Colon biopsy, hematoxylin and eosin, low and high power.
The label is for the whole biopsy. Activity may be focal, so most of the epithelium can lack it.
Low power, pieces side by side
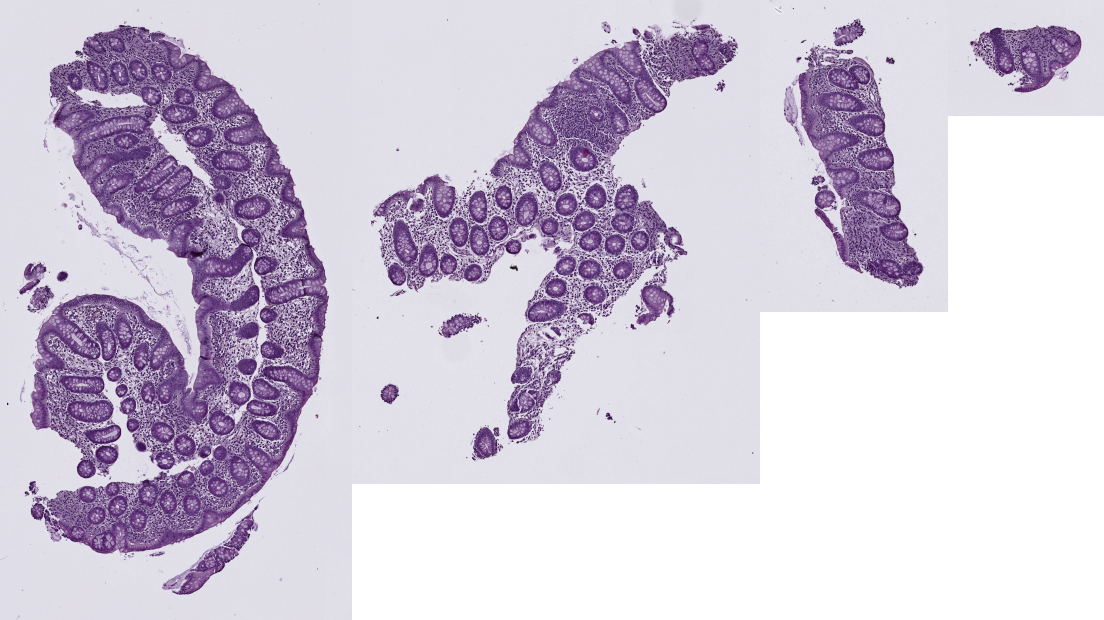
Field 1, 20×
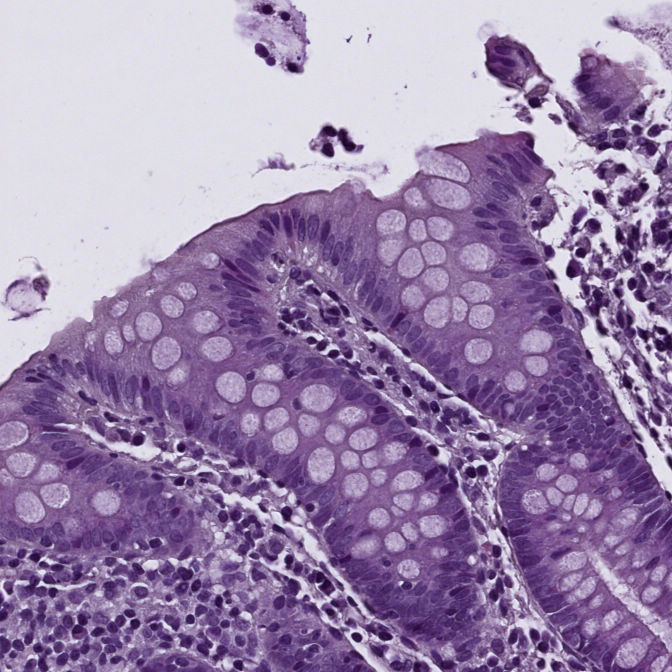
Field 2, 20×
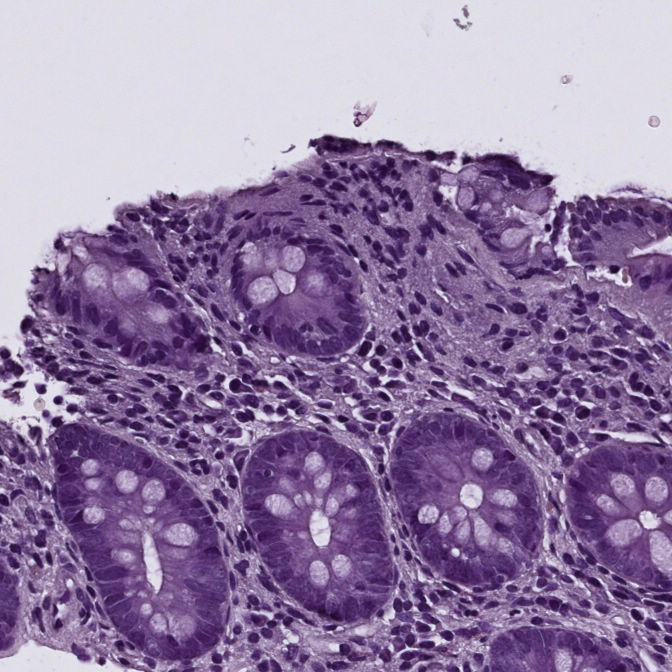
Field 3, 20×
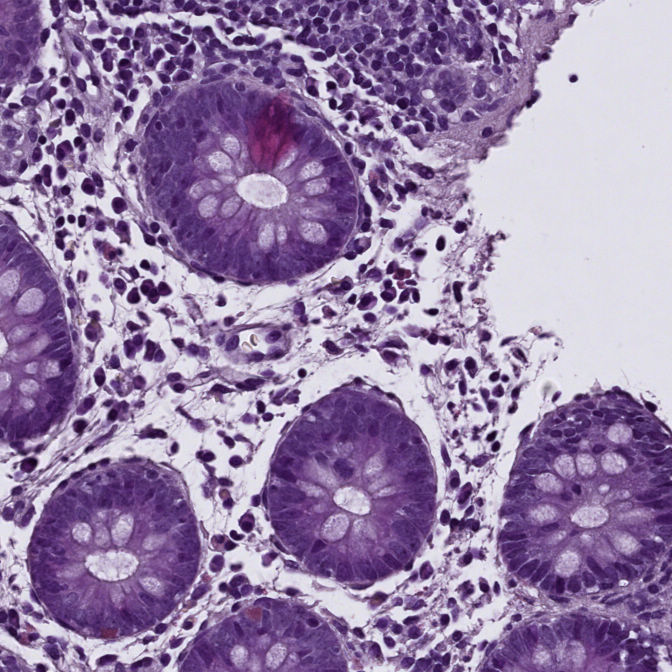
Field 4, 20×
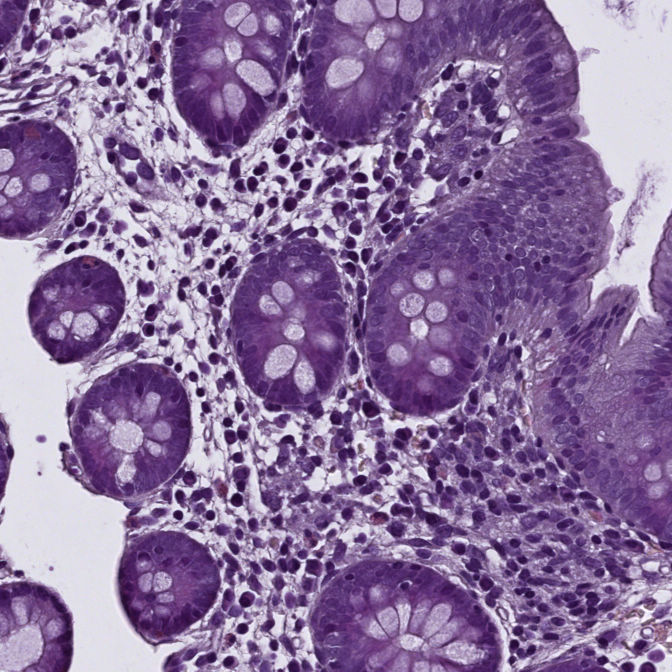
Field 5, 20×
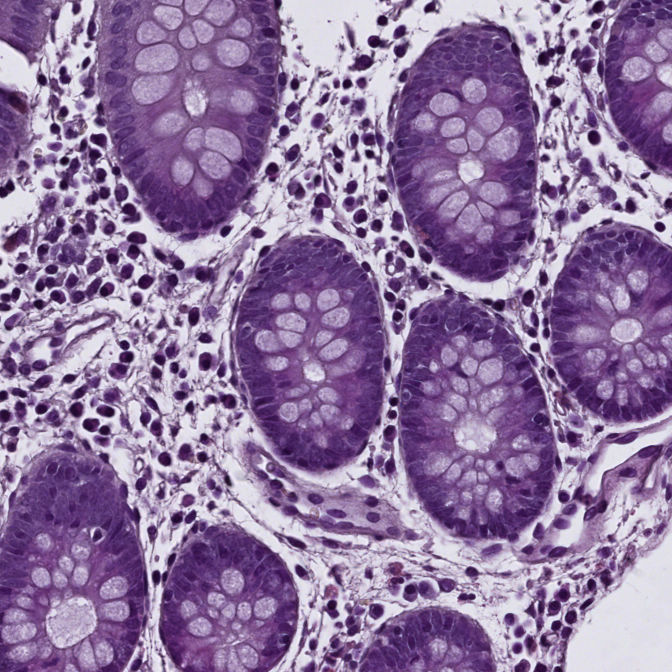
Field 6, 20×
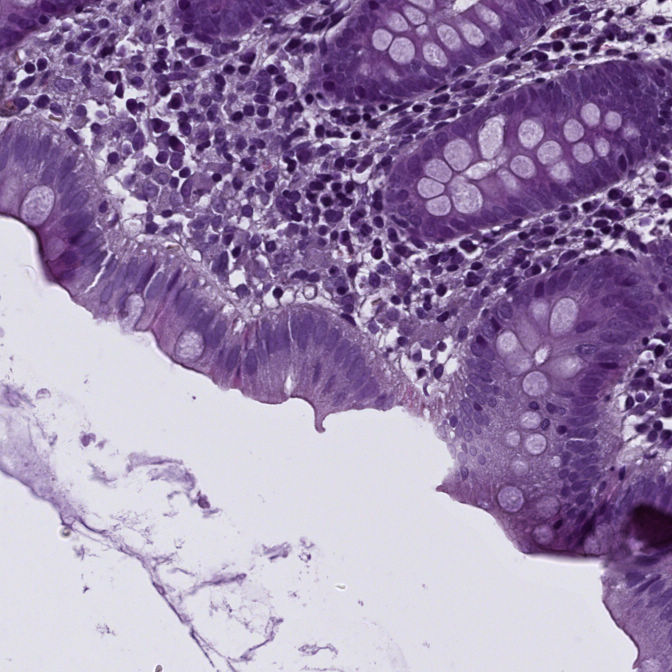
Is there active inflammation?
No active colitis: no neutrophils within the epithelium.